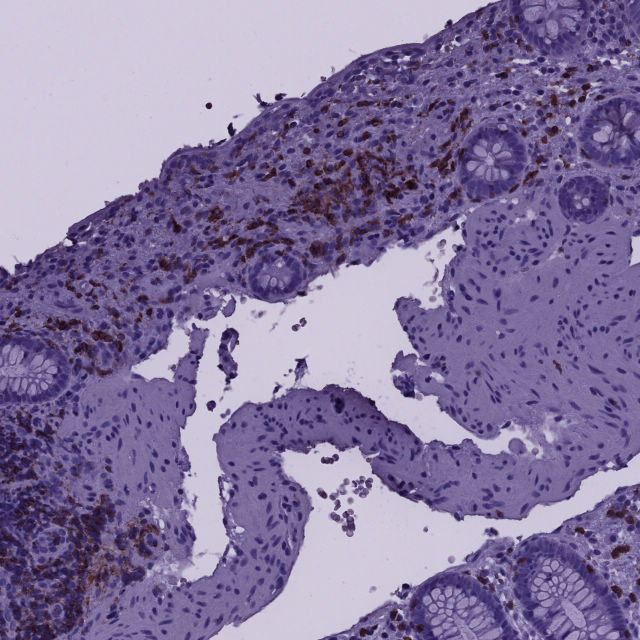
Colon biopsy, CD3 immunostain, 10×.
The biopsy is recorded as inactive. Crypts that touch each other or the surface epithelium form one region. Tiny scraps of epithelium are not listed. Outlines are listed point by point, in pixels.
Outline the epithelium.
495,123 479,127 457,158 460,183 468,193 481,199 509,192 519,181 526,163 526,150 519,137
509,0 518,29 541,52 566,58 579,50 590,16 590,0
630,95 596,105 576,134 578,147 601,167 622,168 639,162 639,101
624,0 626,21 639,37 639,0
281,250 263,254 249,271 249,287 261,299 277,301 287,298 303,282 303,270 299,262
575,176 559,189 558,205 564,216 571,221 589,224 606,211 609,206 609,191 592,176
0,335 0,405 42,403 66,387 70,369 59,349 29,336
409,604 420,639 520,639 490,590 455,571 422,583
524,544 516,560 515,595 544,639 633,639 606,583 576,552 549,537
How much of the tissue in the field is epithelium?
About 10%.